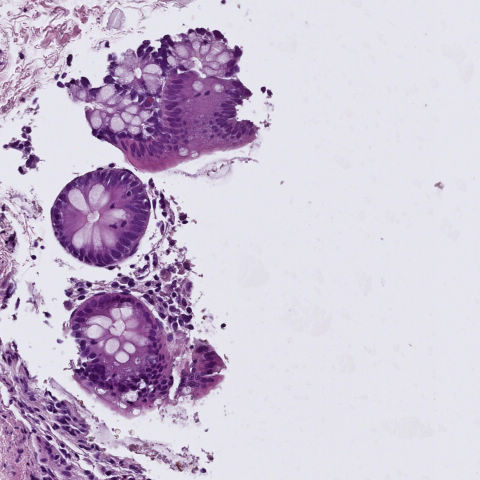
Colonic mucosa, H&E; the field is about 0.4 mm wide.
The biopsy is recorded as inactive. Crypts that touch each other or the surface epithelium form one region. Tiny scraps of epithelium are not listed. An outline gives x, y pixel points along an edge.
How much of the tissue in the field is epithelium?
About 45%.
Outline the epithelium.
(217, 30) (195, 28) (157, 48) (131, 49) (109, 65) (99, 86) (72, 80) (69, 92) (85, 105) (93, 135) (153, 173) (251, 143) (258, 130) (238, 117) (250, 93) (238, 76) (241, 53)
(127, 169) (98, 169) (77, 177) (51, 209) (57, 240) (87, 265) (102, 268) (124, 262) (136, 253) (146, 232) (151, 203) (143, 183)
(73, 314) (71, 333) (83, 360) (75, 373) (78, 384) (122, 417) (199, 400) (222, 378) (224, 364) (207, 342) (200, 342) (176, 373) (161, 322) (131, 295) (97, 295)